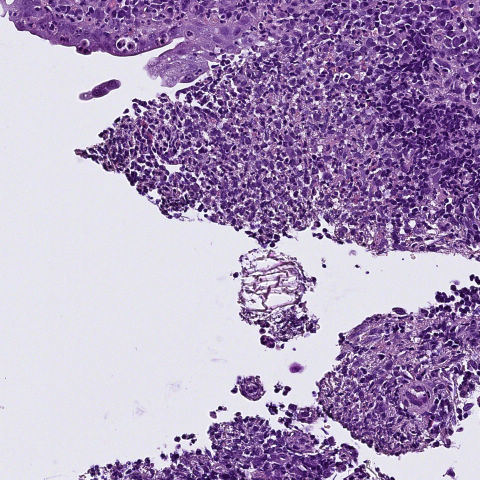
Colonic mucosa, H&E; the field is about 0.4 mm wide.
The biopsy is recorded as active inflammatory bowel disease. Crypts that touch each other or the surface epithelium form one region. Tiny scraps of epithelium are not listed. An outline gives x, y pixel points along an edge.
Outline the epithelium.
0,0 3,14 18,31 28,32 53,45 74,47 86,56 97,51 117,57 136,56 179,39 144,67 150,77 160,77 161,85 170,88 177,83 193,82 210,70 210,62 217,63 223,54 237,54 248,49 258,31 255,16 247,11 226,16 179,15 160,28 139,33 99,28 46,11 40,5 41,0 14,0 9,4
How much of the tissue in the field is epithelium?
About 5%.